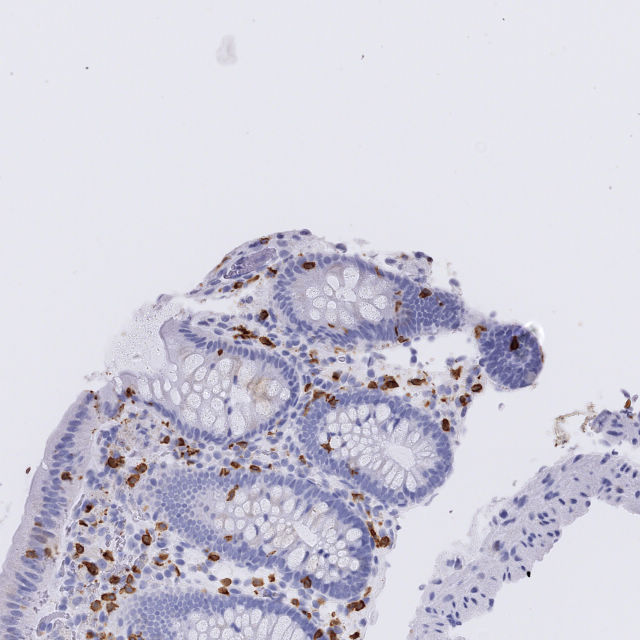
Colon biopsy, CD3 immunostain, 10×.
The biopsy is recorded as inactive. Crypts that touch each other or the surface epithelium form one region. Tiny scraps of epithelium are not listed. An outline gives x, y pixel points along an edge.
Epithelium:
(268, 272) (269, 304) (284, 323) (333, 349) (403, 344) (469, 322) (457, 295) (353, 255) (284, 253)
(296, 366) (276, 352) (215, 335) (183, 311) (158, 330) (162, 367) (123, 369) (99, 389) (83, 391) (46, 442) (0, 574) (0, 639) (36, 639) (43, 587) (100, 425) (141, 408) (194, 444) (241, 447) (280, 427) (297, 404) (302, 382)
(476, 323) (473, 334) (481, 362) (496, 386) (508, 390) (530, 386) (544, 365) (544, 352) (538, 339) (516, 324) (490, 320)
(139, 488) (135, 506) (217, 562) (351, 601) (373, 572) (366, 522) (299, 475) (173, 467)
(307, 404) (297, 421) (306, 454) (324, 472) (382, 503) (419, 503) (453, 468) (446, 432) (405, 397) (365, 388) (322, 394)
(124, 616) (135, 639) (329, 639) (279, 600) (204, 588) (147, 592) (131, 601)
Epithelium makes up about 50% of the tissue, in 6 regions, 2 cut by the border.